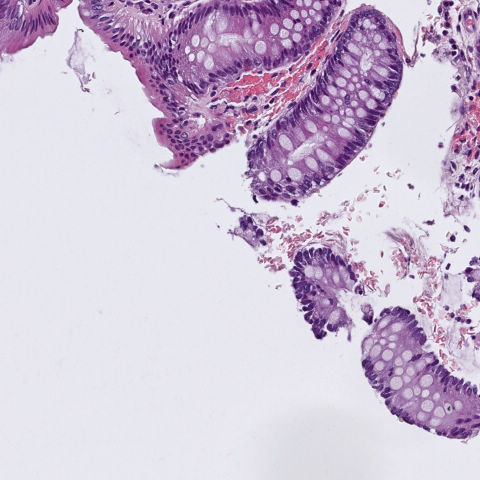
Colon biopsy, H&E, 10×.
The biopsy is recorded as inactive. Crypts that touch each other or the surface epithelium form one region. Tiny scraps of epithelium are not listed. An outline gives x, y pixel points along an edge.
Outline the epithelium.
(0, 57) (17, 53) (38, 38) (52, 35) (59, 25) (58, 12) (73, 0) (39, 0) (34, 5) (0, 0)
(78, 13) (135, 70) (162, 113) (153, 123) (172, 153) (167, 166) (180, 170) (230, 141) (228, 126) (209, 110) (216, 93) (244, 73) (281, 68) (311, 51) (343, 0) (212, 0) (163, 26) (133, 18) (113, 0) (78, 0)
(375, 8) (353, 13) (313, 85) (247, 154) (262, 198) (291, 202) (314, 192) (356, 158) (386, 115) (404, 74) (404, 47)
(229, 232) (233, 237) (241, 238) (253, 249) (257, 245) (266, 246) (268, 244) (263, 230) (255, 224) (251, 215) (241, 217) (238, 220) (238, 224)
(329, 246) (301, 250) (289, 272) (295, 297) (318, 340) (352, 322) (341, 300) (357, 279) (346, 256)
(362, 304) (362, 319) (371, 330) (361, 344) (361, 365) (388, 409) (440, 436) (472, 436) (479, 429) (479, 387) (441, 363) (408, 310) (390, 307) (375, 316) (369, 303)
(474, 256) (461, 275) (467, 282) (473, 284) (472, 295) (479, 302) (479, 256)
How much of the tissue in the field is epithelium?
About 60%.